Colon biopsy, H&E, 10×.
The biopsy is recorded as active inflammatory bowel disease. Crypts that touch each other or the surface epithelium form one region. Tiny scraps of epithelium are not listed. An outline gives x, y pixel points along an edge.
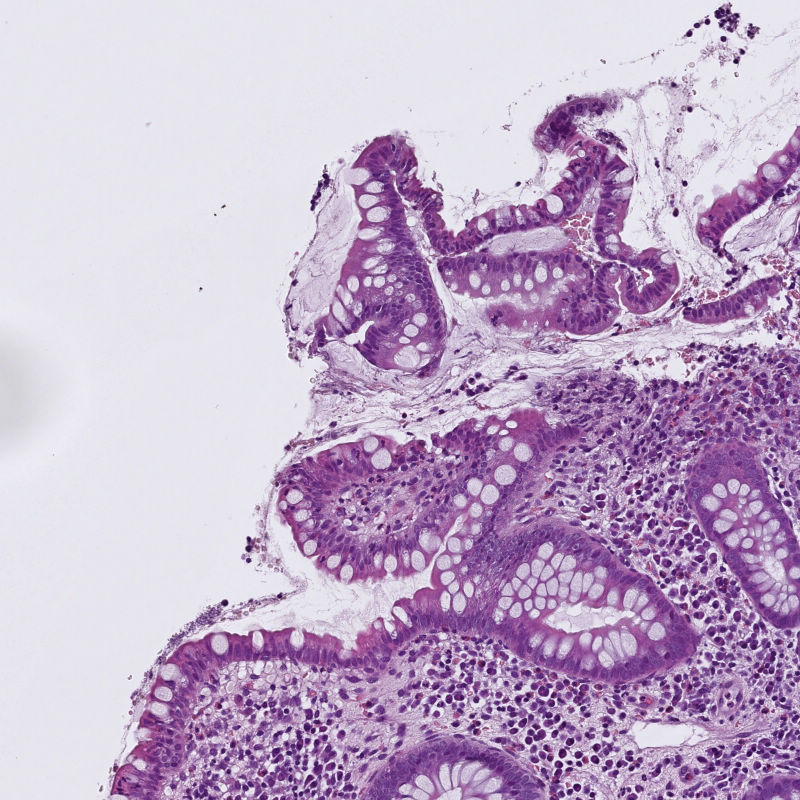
Epithelium:
(614, 97) (575, 99) (537, 128) (536, 148) (569, 160) (550, 191) (531, 205) (494, 207) (457, 232) (440, 213) (441, 195) (417, 176) (414, 149) (398, 134) (377, 138) (352, 167) (365, 174) (352, 185) (360, 222) (328, 311) (314, 324) (313, 347) (367, 324) (360, 352) (390, 371) (392, 384) (434, 375) (447, 345) (447, 317) (411, 217) (441, 256) (443, 283) (489, 301) (484, 317) (496, 329) (539, 339) (547, 332) (592, 336) (612, 327) (624, 308) (637, 315) (661, 308) (680, 281) (677, 262) (665, 249) (637, 250) (622, 240) (635, 174) (587, 133) (589, 122) (616, 108); excluding (599, 190) (593, 236) (600, 254) (607, 260) (605, 263) (595, 263) (575, 247) (569, 245) (549, 250) (511, 251) (504, 254) (473, 252) (474, 249) (497, 236) (524, 233) (561, 224) (579, 209) (594, 189)
(799, 125) (787, 144) (761, 164) (750, 179) (740, 182) (699, 214) (695, 232) (705, 248) (719, 245) (730, 228) (763, 206) (797, 171)
(783, 281) (778, 275) (756, 280) (733, 295) (688, 307) (682, 315) (688, 322) (707, 327) (749, 319) (768, 307) (768, 300) (776, 297)
(700, 640) (650, 578) (623, 567) (582, 530) (561, 519) (508, 528) (513, 508) (538, 487) (550, 456) (575, 441) (582, 425) (516, 408) (434, 433) (433, 448) (457, 454) (461, 470) (410, 527) (392, 535) (351, 532) (334, 516) (333, 504) (346, 484) (404, 469) (424, 458) (428, 446) (421, 439) (399, 443) (368, 433) (286, 469) (276, 510) (302, 555) (345, 585) (387, 577) (403, 581) (427, 569) (429, 585) (397, 599) (389, 617) (378, 617) (349, 647) (333, 635) (297, 627) (214, 631) (184, 644) (150, 688) (137, 744) (116, 773) (109, 799) (161, 799) (185, 762) (187, 722) (198, 693) (241, 664) (382, 673) (405, 643) (425, 631) (497, 637) (522, 659) (612, 684) (671, 669); excluding (550, 623) (550, 618) (560, 609) (578, 604) (591, 610) (613, 610) (623, 615) (613, 624) (579, 631) (566, 631)
(715, 448) (688, 469) (687, 500) (757, 610) (777, 628) (799, 627) (799, 542) (752, 449)
(361, 799) (546, 799) (541, 782) (508, 755) (447, 736) (394, 755)
(799, 777) (765, 778) (747, 794) (746, 799) (799, 799)
Epithelium makes up about 40% of the tissue, in 7 regions, 5 cut by the border.